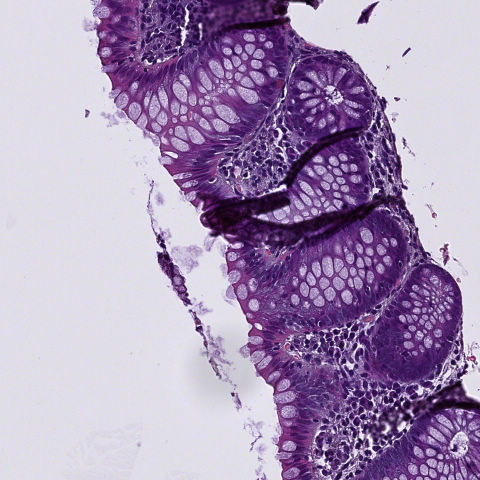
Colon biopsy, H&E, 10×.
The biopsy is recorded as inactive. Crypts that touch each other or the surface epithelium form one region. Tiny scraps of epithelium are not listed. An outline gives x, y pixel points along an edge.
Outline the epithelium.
100,0 97,55 117,106 157,139 203,225 226,242 246,346 272,388 281,477 324,479 311,448 321,417 338,406 340,381 303,364 287,340 366,312 408,258 401,226 365,208 371,177 360,137 374,112 371,90 330,55 305,59 289,78 288,44 270,16 225,23 183,57 147,66 132,1; excluding 285,97 290,125 314,143 292,169 282,190 261,198 243,198 219,175 220,159 245,143 277,99
440,266 419,265 380,318 366,360 379,377 413,382 438,370 448,358 463,316 463,297 457,282
479,402 442,398 353,479 479,479
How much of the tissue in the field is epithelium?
About 65%.